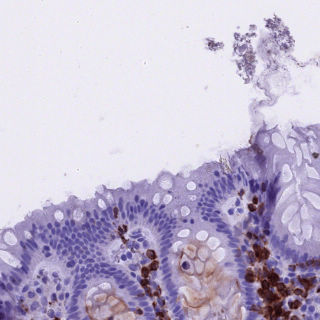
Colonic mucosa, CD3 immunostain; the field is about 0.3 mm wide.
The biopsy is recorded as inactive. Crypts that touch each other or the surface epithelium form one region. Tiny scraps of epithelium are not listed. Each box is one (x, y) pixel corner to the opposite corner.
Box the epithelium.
(0, 123) to (319, 319)
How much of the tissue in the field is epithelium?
About 65%.